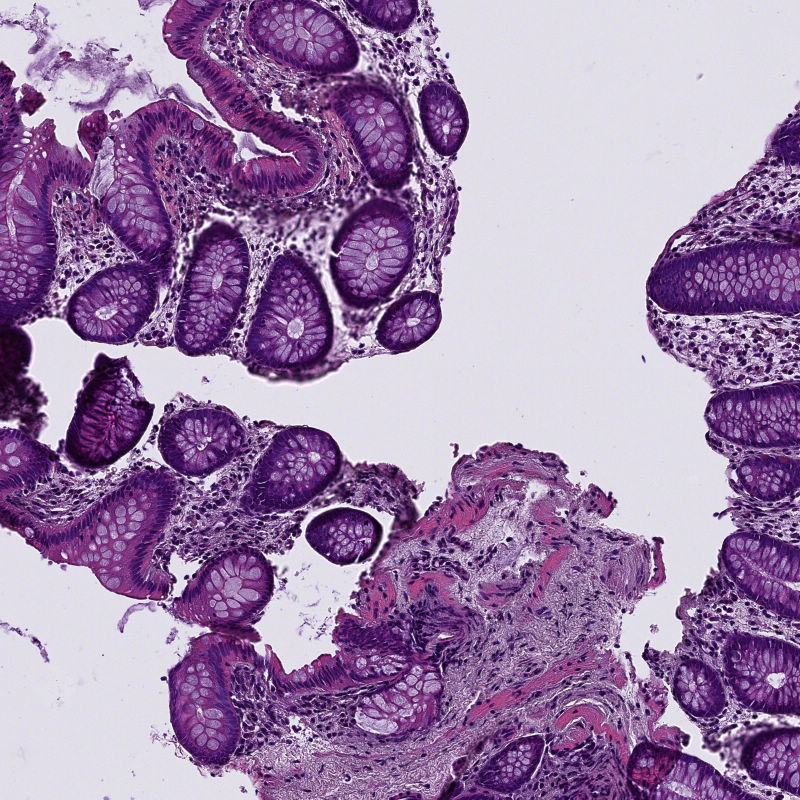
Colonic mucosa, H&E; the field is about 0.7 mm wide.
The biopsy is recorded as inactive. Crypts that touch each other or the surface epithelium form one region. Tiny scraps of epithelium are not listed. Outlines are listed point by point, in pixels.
Epithelium:
227,0 176,0 164,22 165,40 218,114 272,151 253,142 238,144 229,131 171,99 153,102 119,121 96,110 79,124 85,151 70,149 57,140 51,119 38,126 24,123 22,115 32,116 44,100 26,85 14,86 15,75 0,64 3,333 40,307 49,294 59,251 53,197 60,188 97,189 100,216 139,259 95,274 71,297 66,310 67,322 80,338 120,346 131,341 153,313 174,262 176,233 154,165 160,140 188,142 212,169 249,193 296,194 319,180 325,163 317,139 307,129 267,111 241,79 207,52 206,31
251,12 247,35 281,66 331,76 354,69 359,61 346,24 311,0 262,0
349,84 332,98 332,110 372,180 386,190 399,189 413,167 413,126 390,89
345,0 375,27 390,33 407,30 420,11 419,0
433,82 418,97 422,130 433,150 453,155 463,144 463,100 450,87
783,126 774,134 771,140 771,150 779,163 799,169 799,123
224,223 214,223 200,235 187,261 174,336 179,349 191,357 211,354 226,340 247,298 249,249 242,234
285,254 267,276 246,348 269,370 298,373 325,361 334,344 335,323 313,269 299,256
383,199 353,212 332,243 332,280 342,300 360,310 383,303 396,290 417,252 411,219 400,205
799,238 747,239 682,255 652,271 647,292 662,308 692,317 799,314
124,358 97,360 69,426 66,454 84,470 115,463 138,444 153,408 137,393 139,383
434,294 417,291 403,296 390,307 379,322 376,332 379,343 401,353 428,341 442,321 440,302
799,381 722,392 706,408 708,427 747,449 799,448
0,427 1,526 54,562 89,568 117,594 161,601 173,593 174,580 154,562 154,549 178,498 168,474 136,473 79,517 42,524 13,505 12,493 50,472 52,452 24,428
229,412 215,408 184,410 170,419 159,436 159,447 166,462 192,478 213,474 241,451 246,439 239,420
334,439 309,426 291,426 277,434 246,487 242,506 258,514 285,512 320,495 344,462
307,527 306,539 311,547 341,566 369,560 376,553 384,534 375,518 352,508 328,511
737,469 740,487 765,503 786,498 799,489 799,458 753,456 746,458
173,601 176,616 208,629 191,643 168,676 176,738 201,764 224,765 238,744 241,721 232,704 230,679 234,665 249,664 265,674 281,697 377,683 358,697 350,711 374,723 384,722 378,739 387,743 402,742 430,729 443,714 447,681 438,661 416,653 390,627 371,624 341,608 335,618 334,654 321,655 287,672 278,657 259,653 255,648 259,636 251,624 269,603 276,585 273,567 253,547 240,545 214,556
727,537 720,561 741,593 764,609 799,622 799,546 750,529
733,634 723,649 723,663 737,699 760,714 799,716 799,648 774,637
543,740 527,736 511,742 494,755 477,776 489,792 466,794 457,799 510,799 506,795 525,785 537,769 545,746
626,764 634,799 763,799 701,759 655,742 637,746
683,659 676,667 672,680 675,700 684,712 697,718 709,719 718,715 726,702 726,692 719,676 699,659
752,736 741,754 741,762 750,776 799,797 799,727 774,728
Epithelium makes up about 45% of the tissue, in 25 regions, 13 cut by the border.